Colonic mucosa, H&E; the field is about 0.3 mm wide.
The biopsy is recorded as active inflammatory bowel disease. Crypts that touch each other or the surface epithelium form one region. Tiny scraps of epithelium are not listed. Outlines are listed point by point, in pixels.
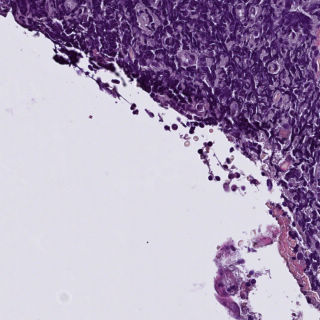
There is no epithelium in this field.